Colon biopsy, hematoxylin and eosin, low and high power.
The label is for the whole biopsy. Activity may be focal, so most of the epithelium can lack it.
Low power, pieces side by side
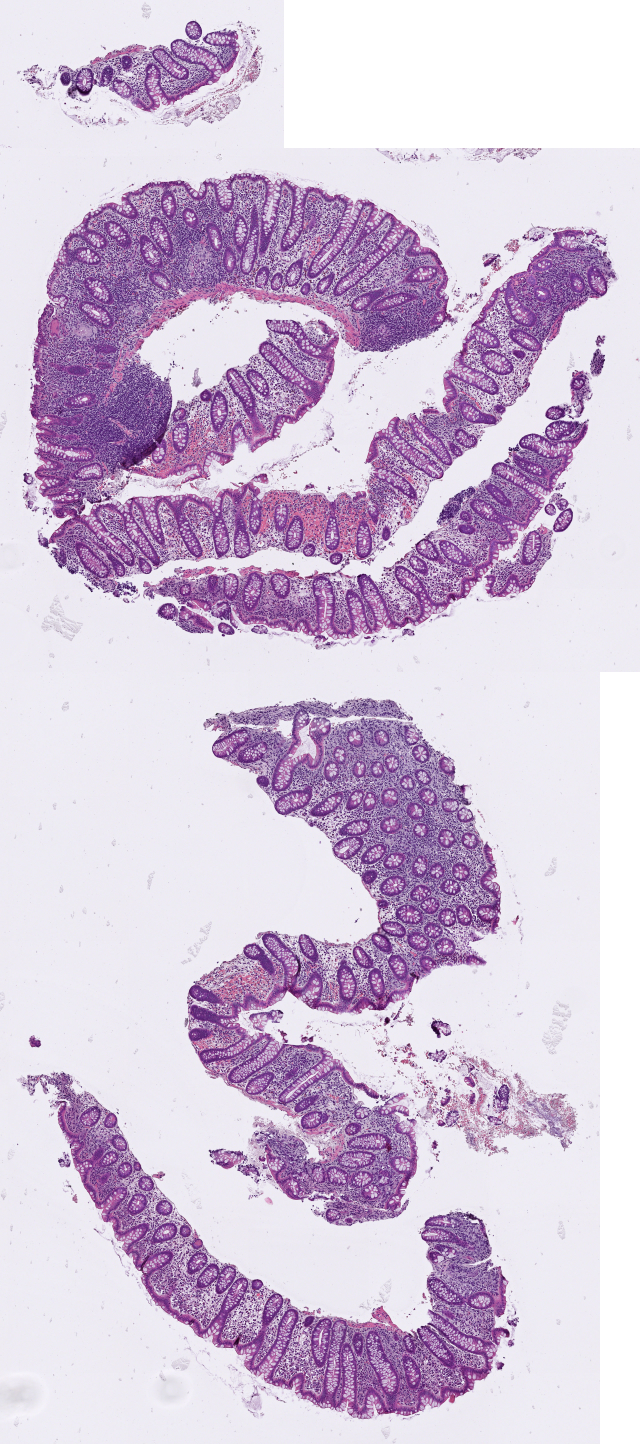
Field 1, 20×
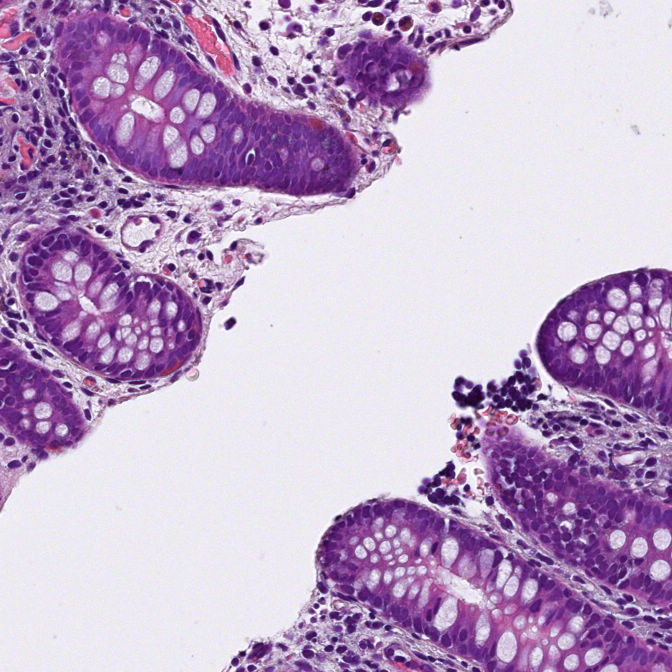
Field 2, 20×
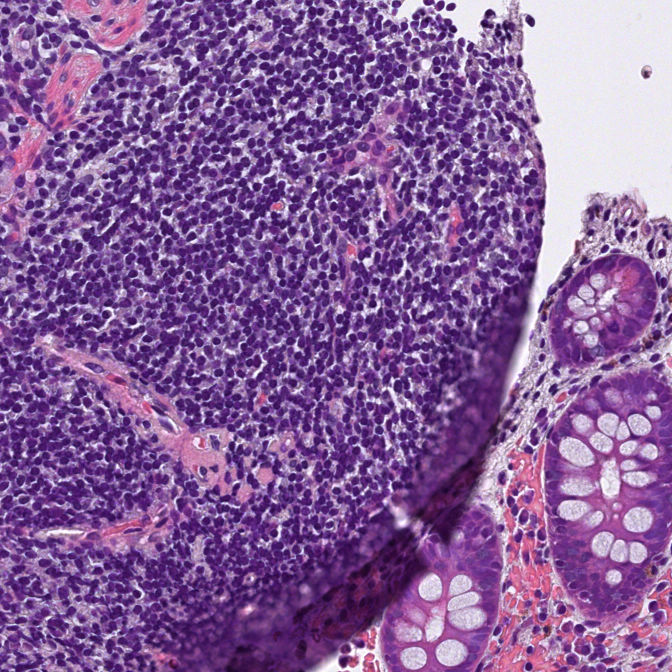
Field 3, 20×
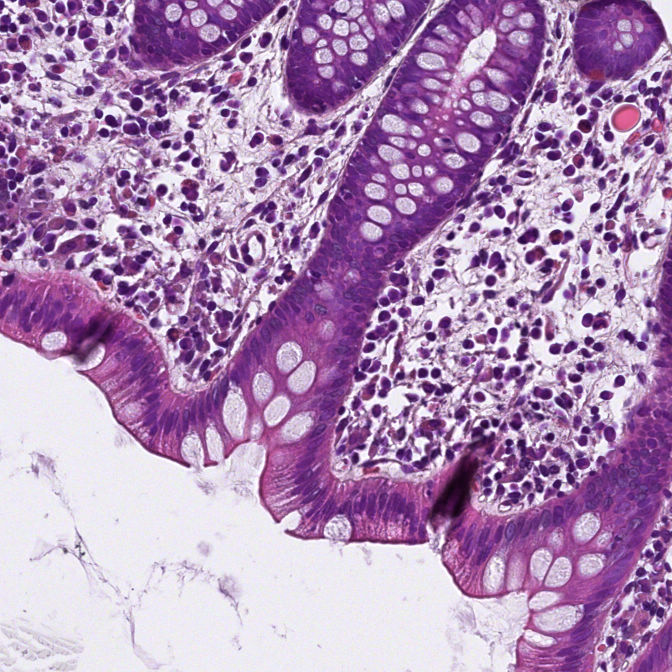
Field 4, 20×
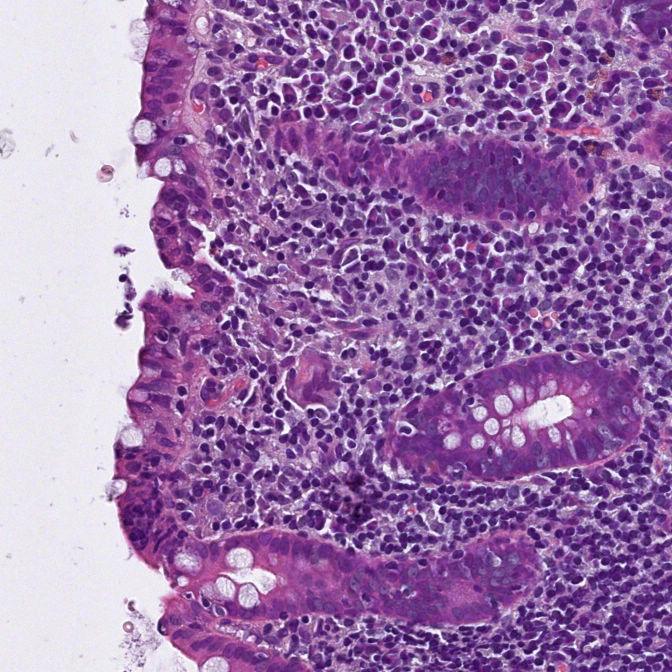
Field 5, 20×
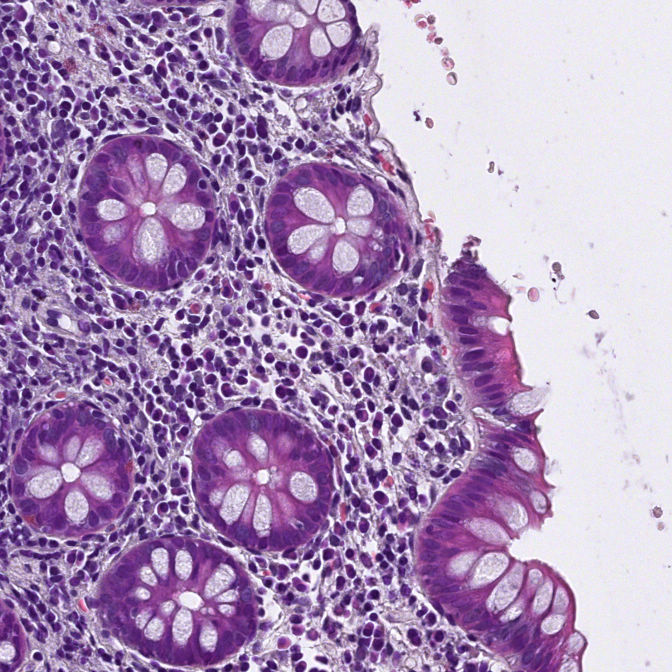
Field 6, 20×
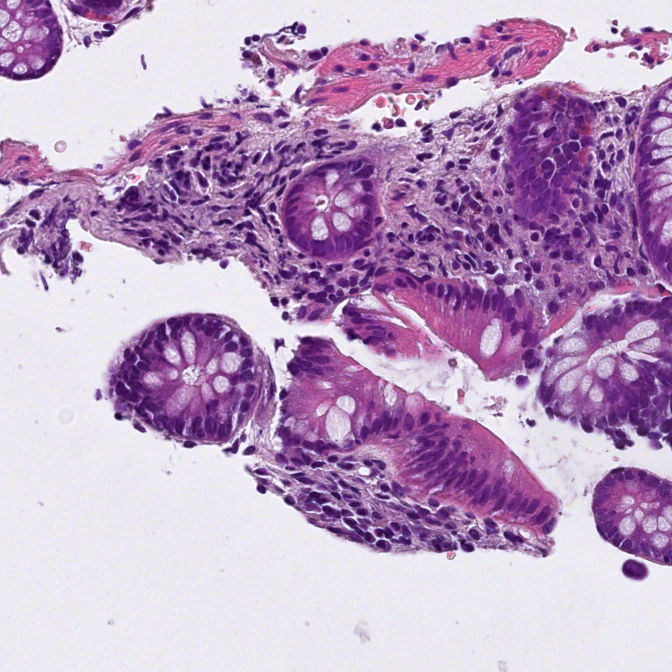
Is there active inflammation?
Colonic mucosa without active inflammation.